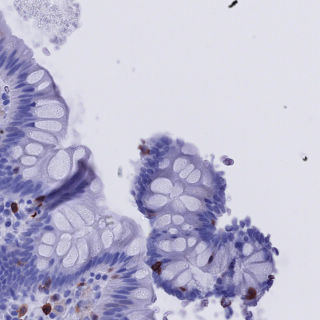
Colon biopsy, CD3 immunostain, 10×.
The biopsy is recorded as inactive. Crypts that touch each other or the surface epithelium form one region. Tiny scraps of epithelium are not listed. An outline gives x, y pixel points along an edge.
Epithelium:
(0, 10) (0, 78) (11, 98) (0, 193) (43, 204) (14, 244) (0, 245) (0, 299) (57, 291) (101, 269) (109, 280) (97, 319) (157, 319) (156, 287) (188, 302) (240, 297) (255, 306) (275, 280) (275, 253) (254, 227) (218, 226) (227, 202) (223, 175) (181, 139) (158, 134) (143, 142) (132, 193) (149, 224) (145, 237) (135, 220) (104, 203) (91, 151) (66, 143) (70, 108)
Epithelium makes up about 75% of the tissue, in 1 region, 1 cut by the border.